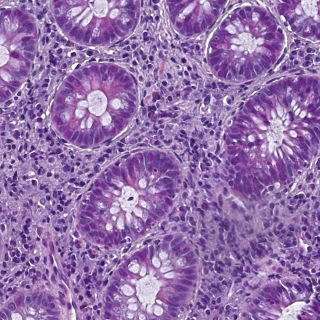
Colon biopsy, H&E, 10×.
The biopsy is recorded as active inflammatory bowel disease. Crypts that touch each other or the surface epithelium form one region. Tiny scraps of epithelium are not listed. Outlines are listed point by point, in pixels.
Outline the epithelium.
19,8 0,12 0,105 17,92 30,74 38,50 36,23
51,0 53,17 64,33 88,46 105,46 127,36 140,15 138,0
117,65 84,66 63,83 55,97 52,120 69,142 94,147 129,124 139,93 131,75
166,11 173,27 190,37 211,28 228,0 166,0
261,7 246,6 234,11 209,42 208,63 219,78 233,83 254,80 277,61 285,37 273,15
319,79 275,82 241,108 224,139 223,178 235,195 253,200 287,184 318,154
277,0 278,13 294,32 307,39 319,39 319,0
173,157 147,150 105,171 78,208 77,228 82,235 109,248 146,235 168,213 179,192 182,175
191,245 182,236 169,234 127,258 103,296 102,319 180,319 200,270; excluding 152,275 161,284 151,307 152,310 149,312 139,299 137,282 144,277
63,312 53,293 34,289 13,298 0,311 0,319 63,319
319,292 302,280 270,283 248,301 243,319 278,319 296,302 304,303 297,319 319,319
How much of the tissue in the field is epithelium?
About 45%.